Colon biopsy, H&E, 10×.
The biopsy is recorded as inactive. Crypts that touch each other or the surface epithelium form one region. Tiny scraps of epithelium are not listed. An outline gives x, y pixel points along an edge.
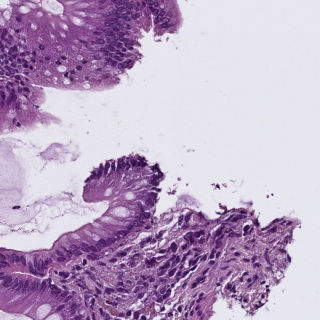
Epithelium:
(0, 134) (38, 122) (46, 88) (116, 85) (139, 58) (144, 31) (177, 30) (177, 0) (10, 0) (0, 7)
(158, 165) (137, 154) (99, 163) (86, 180) (82, 197) (93, 205) (104, 203) (107, 208) (101, 216) (63, 234) (49, 247) (0, 248) (0, 310) (27, 319) (88, 319) (85, 306) (73, 292) (38, 277) (80, 258) (110, 251) (146, 228) (163, 174)
Epithelium makes up about 45% of the tissue, in 2 regions, 2 cut by the border.